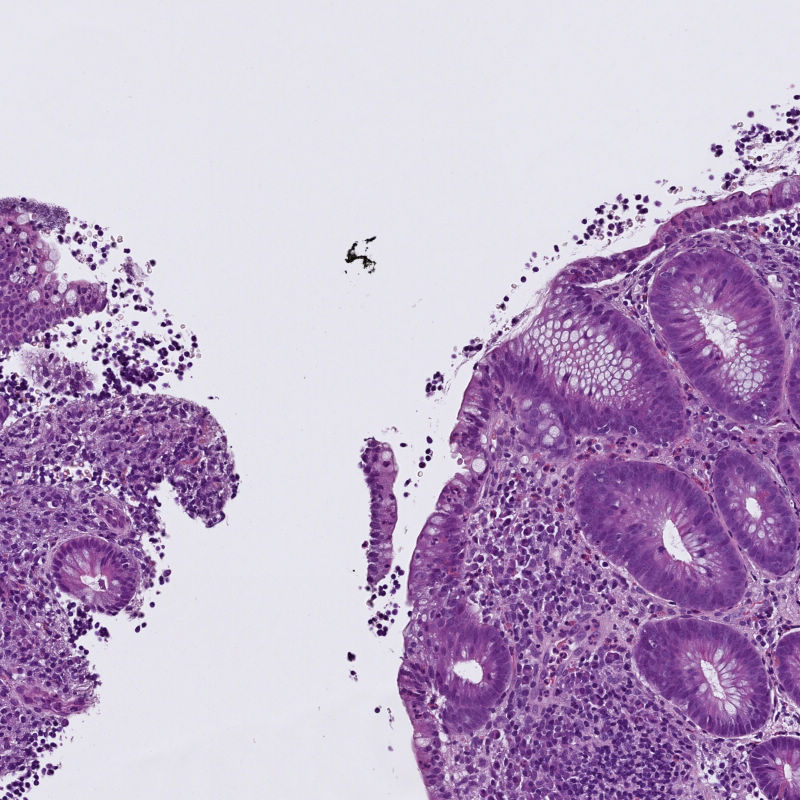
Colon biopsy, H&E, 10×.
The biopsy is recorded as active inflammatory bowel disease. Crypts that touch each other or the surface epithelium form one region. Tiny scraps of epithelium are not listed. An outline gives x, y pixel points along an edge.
Epithelium:
19,211 0,211 0,353 109,303 96,283 58,279 53,250
799,172 751,193 687,208 641,246 571,263 550,283 530,324 477,366 449,439 463,471 441,491 416,541 407,579 413,610 397,684 428,799 454,799 439,735 480,729 512,669 506,642 480,620 463,590 465,525 493,468 494,415 503,413 519,442 549,460 570,455 578,437 626,435 659,444 684,436 684,398 669,364 643,329 593,286 681,239 799,204
680,255 653,282 649,305 690,383 712,406 742,424 761,425 779,409 788,360 774,303 751,269 732,254 708,249
799,352 792,363 787,387 790,409 799,423
372,441 362,459 370,490 368,582 375,584 389,573 392,566 393,533 398,521 398,502 393,488 398,466 388,445
583,467 575,509 584,534 607,559 685,608 724,610 741,600 744,564 691,477 611,457; excluding 667,521 670,521 676,529 683,548 690,556 689,560 686,561 679,559 668,551 663,537
728,452 717,461 712,476 723,517 758,567 776,577 785,575 793,566 799,532 786,498 770,472 741,451
788,431 779,438 777,457 782,475 799,503 799,432
69,540 51,558 50,573 60,590 92,612 109,616 119,612 138,588 137,562 126,551 95,537
643,628 634,651 639,671 704,730 737,738 768,722 769,680 758,651 742,634 693,619 662,620
795,632 778,645 776,666 784,690 799,707 799,632
756,747 749,758 749,766 768,799 799,799 799,739 776,737
Epithelium makes up about 40% of the tissue, in 12 regions, 7 cut by the border.